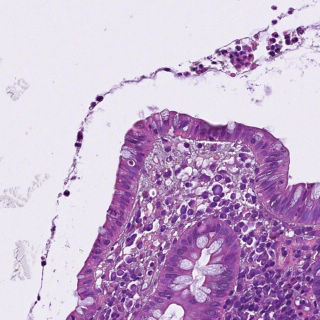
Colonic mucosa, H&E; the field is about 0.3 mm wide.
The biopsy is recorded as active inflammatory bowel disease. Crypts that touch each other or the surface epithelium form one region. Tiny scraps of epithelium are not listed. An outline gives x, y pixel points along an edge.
Epithelium:
(319, 182) (290, 184) (288, 149) (279, 138) (260, 127) (236, 121) (213, 124) (176, 111) (158, 112) (137, 122) (126, 134) (105, 221) (77, 276) (78, 301) (66, 319) (88, 319) (98, 308) (95, 269) (121, 234) (133, 208) (146, 160) (164, 138) (224, 142) (248, 148) (255, 159) (255, 181) (265, 205) (276, 215) (303, 224) (319, 225)
(234, 231) (217, 220) (186, 231) (168, 253) (155, 293) (133, 319) (159, 319) (173, 303) (183, 310) (180, 319) (222, 319) (241, 258)
Epithelium makes up about 35% of the tissue, in 2 regions, 2 cut by the border.